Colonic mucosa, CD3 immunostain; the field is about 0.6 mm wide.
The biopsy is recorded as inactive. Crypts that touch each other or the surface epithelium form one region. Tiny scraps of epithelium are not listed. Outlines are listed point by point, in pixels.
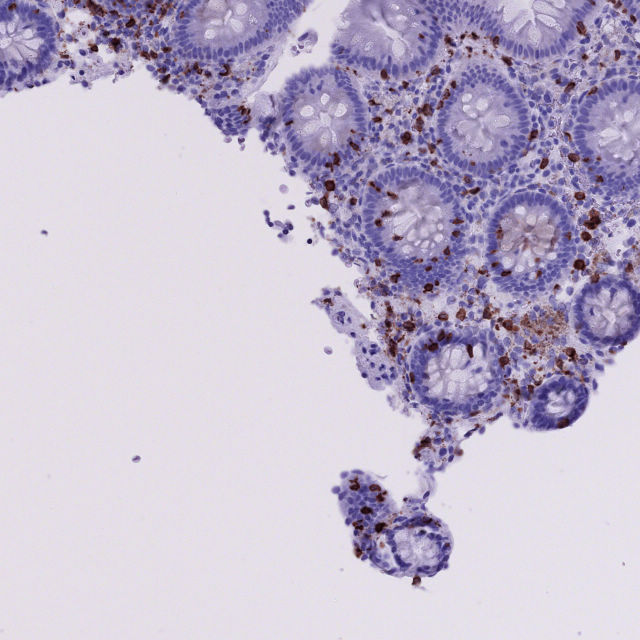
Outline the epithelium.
26,0 0,5 0,92 41,75 58,52 55,21
100,0 110,10 124,15 148,12 168,0
172,43 186,59 231,63 290,37 314,0 188,0 173,24
273,120 302,168 315,174 345,171 368,138 368,113 354,72 409,79 459,36 521,61 548,62 573,46 605,3 615,4 639,27 639,0 532,0 530,10 515,14 506,0 353,0 329,46 329,61 288,79 272,97
473,58 451,81 438,107 436,132 447,160 487,177 522,158 532,139 532,112 494,62
615,79 592,89 573,108 571,128 588,180 610,197 639,192 639,82
394,167 366,191 365,232 411,297 442,299 458,289 469,255 464,206 438,176
523,192 507,199 491,216 486,258 500,290 519,300 534,300 568,274 577,256 572,216 557,200 543,193
420,340 410,363 411,380 422,403 446,414 475,415 486,410 504,382 507,360 498,340 483,331 438,331
583,385 568,379 558,379 539,389 531,407 533,425 542,432 552,432 574,423 585,412 589,393
594,279 575,299 574,326 592,343 622,348 639,332 639,291 626,278
354,477 344,485 341,494 343,518 358,534 366,533 389,521 398,510 389,494 367,477
423,514 405,519 386,531 396,563 413,579 437,575 446,567 451,554 451,540 435,520
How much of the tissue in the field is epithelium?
About 50%.